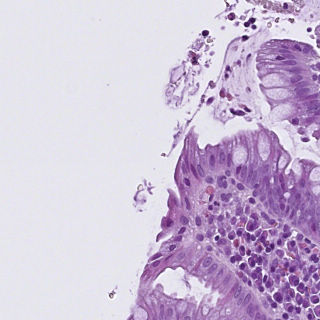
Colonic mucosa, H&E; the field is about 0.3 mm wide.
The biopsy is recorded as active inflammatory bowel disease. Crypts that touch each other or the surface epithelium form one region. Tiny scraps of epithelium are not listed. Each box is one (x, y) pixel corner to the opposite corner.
Epithelium makes up about 45% of the tissue, in 2 regions, 2 cut by the border.
Epithelium:
(128, 126) to (319, 319)
(256, 25) to (319, 148)